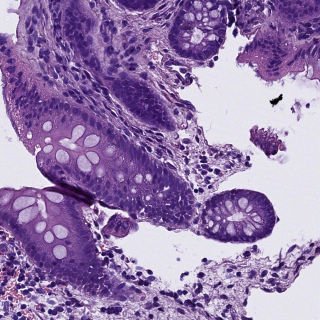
Colonic mucosa, H&E; the field is about 0.3 mm wide.
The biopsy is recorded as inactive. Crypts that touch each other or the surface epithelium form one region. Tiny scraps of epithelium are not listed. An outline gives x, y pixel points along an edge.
Epithelium makes up about 50% of the tissue, in 6 regions, 4 cut by the border.
Epithelium:
(0, 33) (6, 110) (18, 137) (50, 183) (43, 188) (0, 188) (0, 225) (12, 233) (30, 260) (61, 283) (93, 299) (125, 301) (133, 290) (99, 258) (86, 218) (88, 205) (97, 197) (128, 213) (127, 217) (115, 213) (100, 231) (105, 240) (121, 239) (137, 229) (139, 217) (156, 225) (185, 227) (196, 211) (192, 192) (178, 175) (111, 125) (50, 90) (12, 38)
(63, 0) (60, 24) (76, 58) (91, 72) (100, 76) (112, 94) (137, 119) (159, 130) (174, 131) (176, 123) (158, 92) (142, 80) (120, 72) (111, 62) (111, 56) (98, 36) (98, 22) (84, 2)
(235, 0) (185, 0) (169, 29) (168, 43) (172, 50) (195, 62) (218, 53) (235, 16)
(276, 0) (274, 18) (258, 31) (237, 61) (253, 67) (271, 83) (287, 75) (305, 74) (319, 84) (319, 38) (295, 44) (284, 33) (300, 20) (318, 16) (319, 0)
(198, 218) (204, 235) (224, 244) (255, 243) (271, 234) (277, 220) (265, 195) (242, 188) (214, 195)
(250, 131) (250, 139) (268, 156) (275, 155) (283, 148) (283, 144) (276, 136) (256, 128)